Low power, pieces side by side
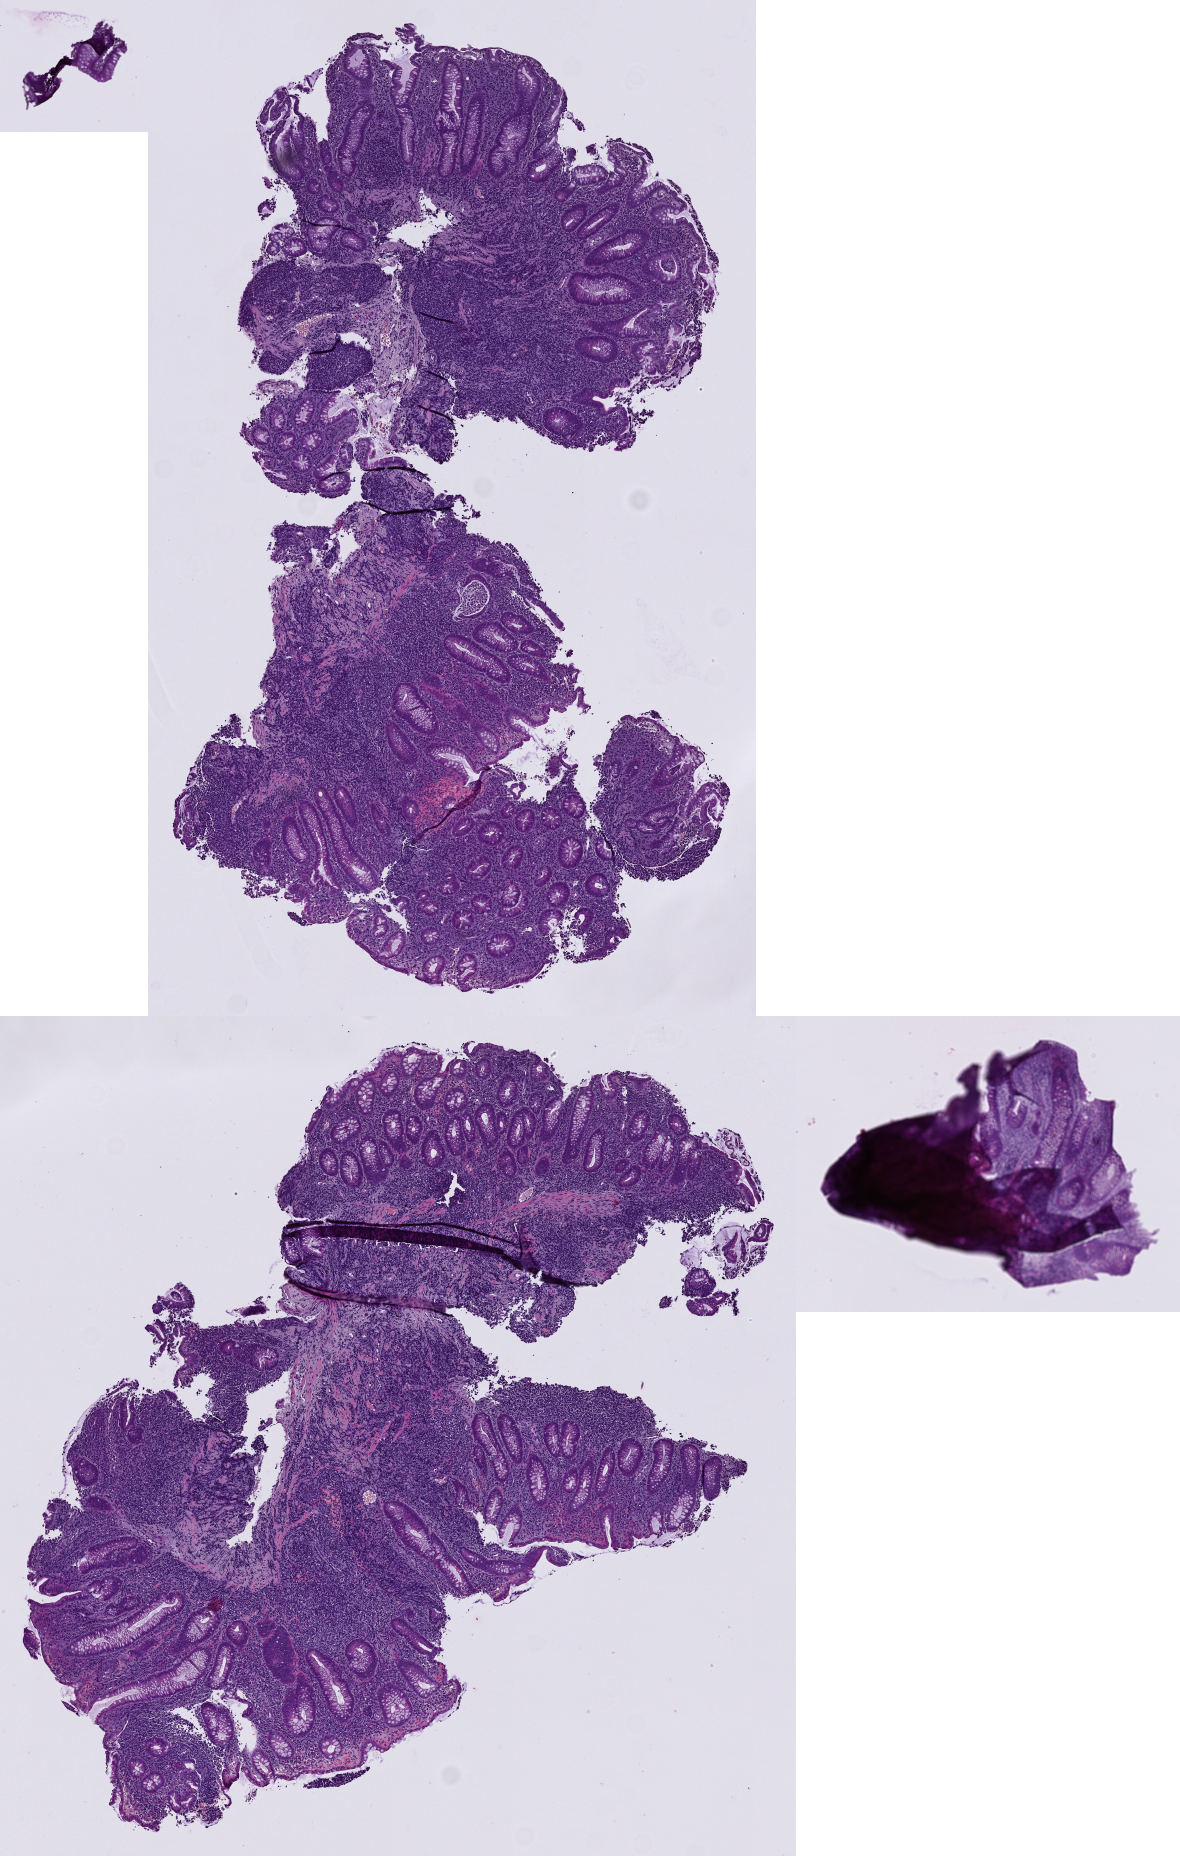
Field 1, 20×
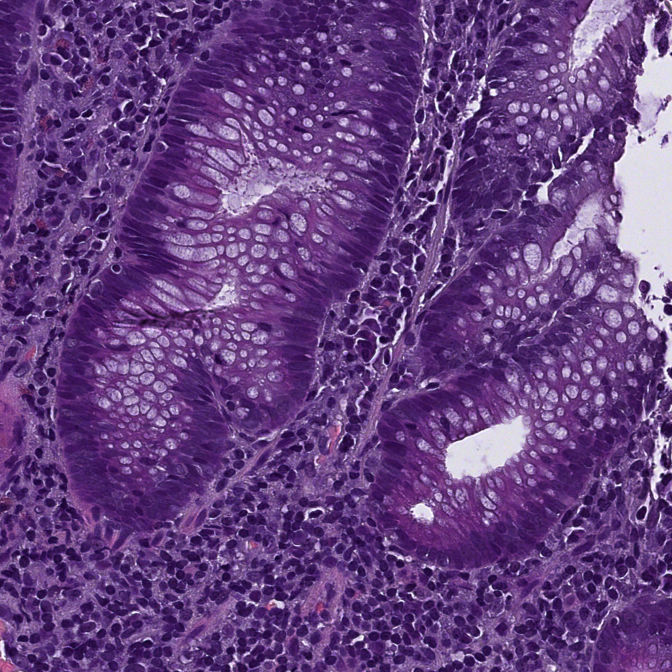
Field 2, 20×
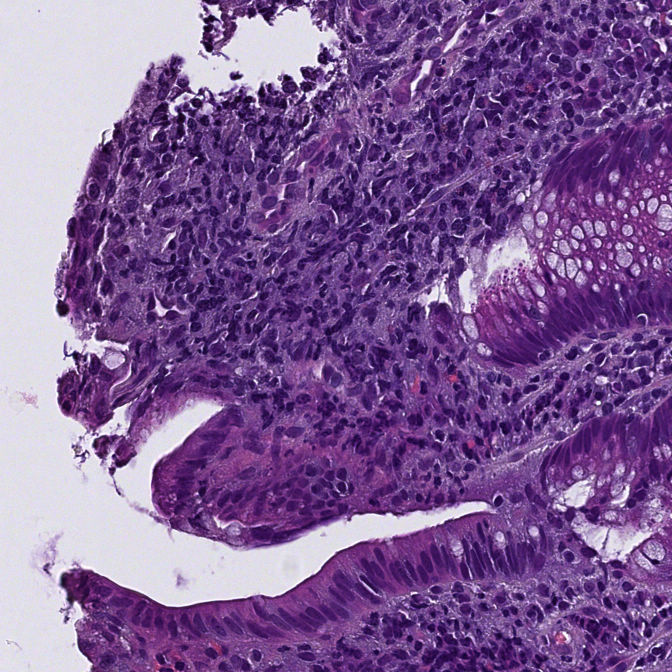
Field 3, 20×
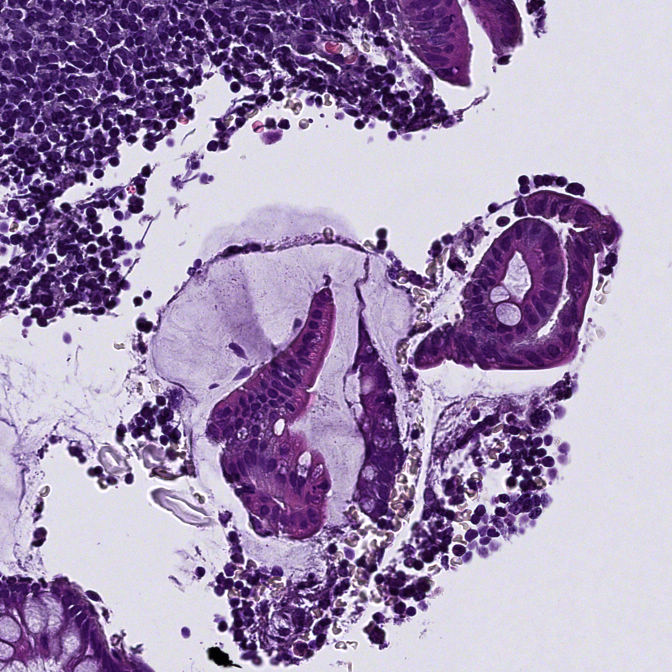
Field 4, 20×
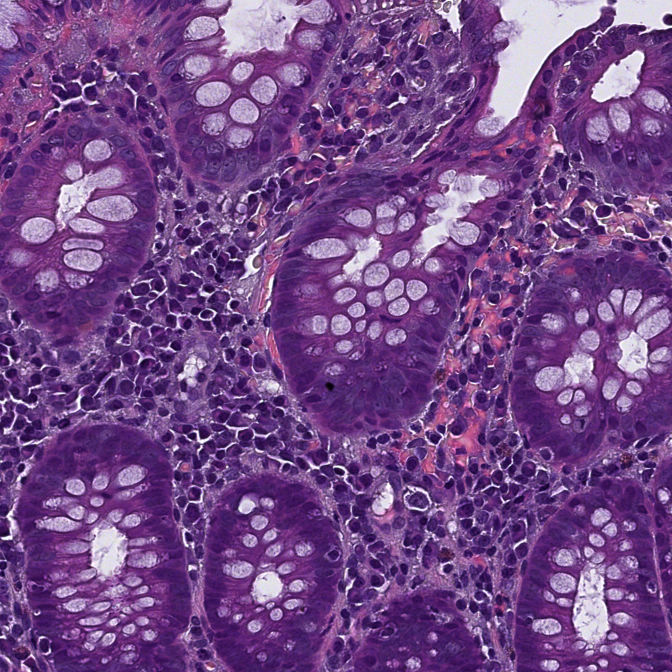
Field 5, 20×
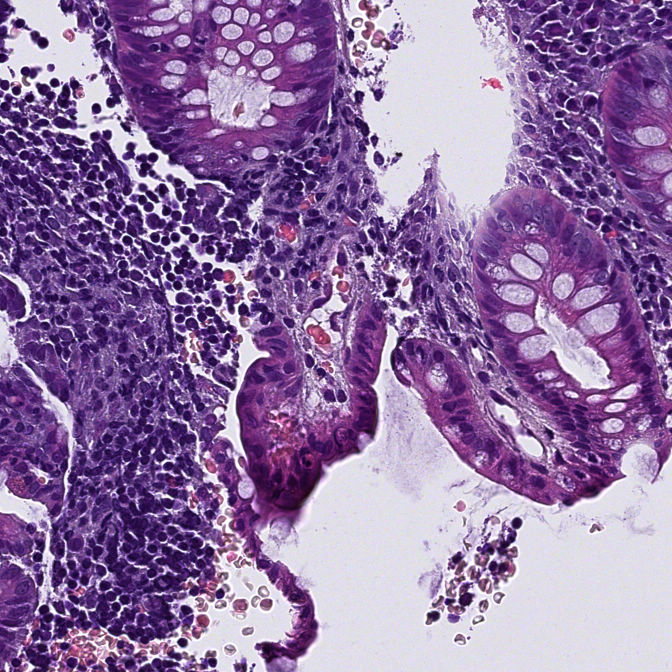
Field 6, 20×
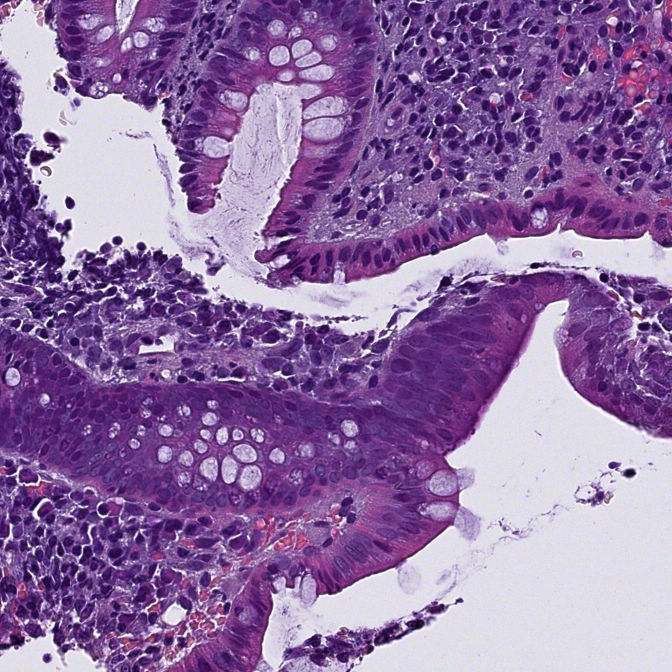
Endoscopic colon biopsy, H&E.
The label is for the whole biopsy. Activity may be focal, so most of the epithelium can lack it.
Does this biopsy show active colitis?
Colonic mucosa with active inflammation (intraepithelial neutrophils), in inflammatory bowel disease.